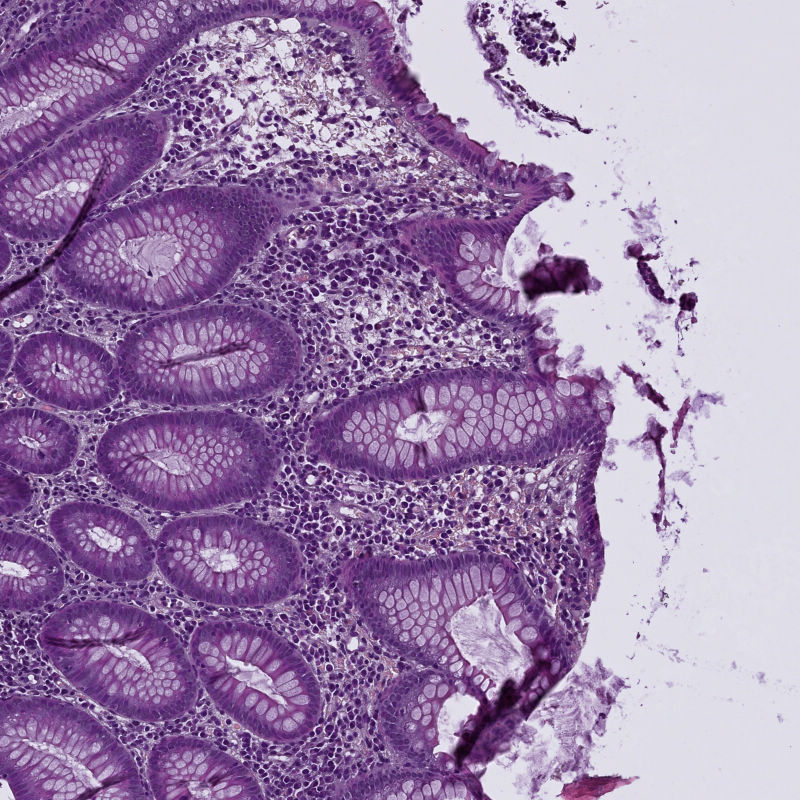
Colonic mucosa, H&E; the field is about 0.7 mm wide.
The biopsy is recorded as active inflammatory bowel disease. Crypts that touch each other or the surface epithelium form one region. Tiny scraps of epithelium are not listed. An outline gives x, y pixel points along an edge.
Epithelium makes up about 55% of the tissue, in 15 regions, 10 cut by the border.
Epithelium:
167,120 158,112 107,119 35,157 0,182 0,226 19,239 41,242 80,225 157,162 168,137
0,69 0,172 78,123 118,106 160,63 203,33 245,19 277,18 330,25 351,35 362,75 425,141 462,171 498,191 521,195 516,206 493,221 412,218 393,227 386,241 433,268 460,303 518,334 526,363 522,371 493,365 428,370 358,394 314,423 311,448 340,469 392,482 582,455 585,463 573,508 576,549 584,575 601,574 606,546 596,480 615,409 609,385 587,375 563,376 564,360 552,330 534,314 521,311 518,290 494,286 484,276 527,216 552,198 567,202 574,197 572,176 533,163 510,163 460,131 409,70 396,46 393,23 379,3 101,0 70,27
285,206 255,186 173,189 70,235 56,252 55,275 72,297 96,307 180,308 223,288 279,229; excluding 168,238 173,244 174,253 177,256 168,271 155,276 150,270 144,271 135,265 146,240
0,328 0,385 10,366 14,350 13,341
34,274 26,274 0,288 0,319 32,310 44,298 45,289
302,350 278,319 250,306 208,305 135,328 113,355 84,337 35,336 17,354 14,372 33,396 68,411 98,409 121,394 157,405 207,406 282,388 299,371
0,465 0,517 25,509 31,502 33,491 21,477
0,414 0,460 26,473 48,476 66,469 75,459 78,436 63,419 30,407
50,519 73,561 109,582 146,578 157,564 170,584 193,598 246,608 280,602 299,585 302,560 294,543 249,518 181,518 155,542 134,517 100,503 70,502
97,448 97,461 110,482 131,499 169,513 209,510 255,497 270,485 279,466 260,425 219,411 133,418 111,428
0,527 0,608 24,613 55,599 64,587 65,576 53,551 33,536
42,632 48,657 72,684 130,719 157,722 185,713 196,698 198,678 223,711 269,740 300,739 321,711 321,691 310,667 292,645 265,628 205,624 192,638 192,662 162,621 114,601 74,604
508,559 480,548 411,561 362,554 349,562 345,584 356,610 414,669 376,700 379,728 400,765 355,778 333,799 493,799 482,784 487,765 511,751 517,726 571,671 583,646; excluding 472,697 479,703 479,707 470,720 464,723 456,733 456,745 448,751 437,751 436,748 440,745 439,716 445,702 454,696; excluding 463,608 484,598 494,602 506,627 521,644 524,672 520,678 499,682 494,672 465,656 451,632 451,620
0,702 0,779 15,799 149,799 128,751 88,713 47,697
151,752 148,778 157,799 264,799 251,772 206,740 173,737